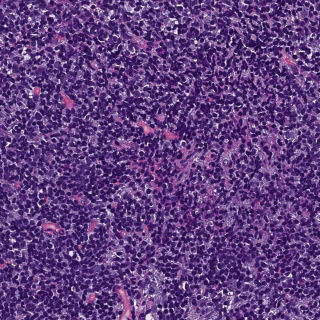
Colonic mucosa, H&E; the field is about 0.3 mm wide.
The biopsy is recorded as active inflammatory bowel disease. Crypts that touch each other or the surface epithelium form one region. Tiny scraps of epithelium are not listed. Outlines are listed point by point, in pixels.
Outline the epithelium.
There is no epithelium in this field.